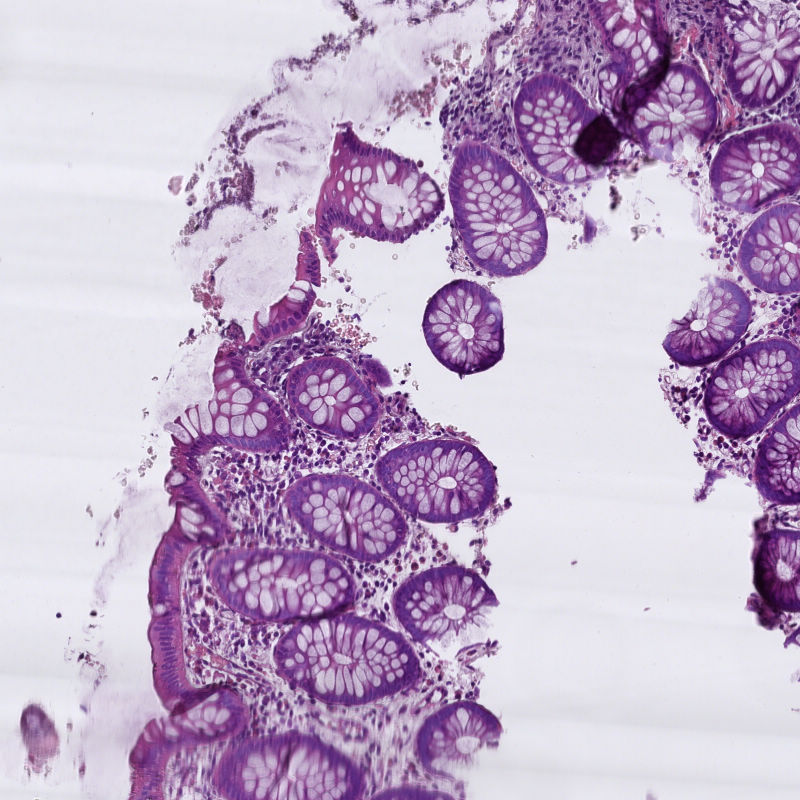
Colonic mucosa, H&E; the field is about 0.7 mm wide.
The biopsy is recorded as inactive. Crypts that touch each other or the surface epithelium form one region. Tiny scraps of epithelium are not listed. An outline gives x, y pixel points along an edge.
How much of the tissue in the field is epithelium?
About 50%.
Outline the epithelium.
513,105 532,167 570,187 601,177 625,143 652,163 672,162 685,143 704,149 721,115 703,75 675,61 663,0 585,0 607,54 594,82 598,108 549,73 527,82
791,127 761,127 731,137 720,148 709,180 716,200 727,210 747,214 799,190 799,138
799,0 769,0 767,14 732,14 717,30 727,85 743,107 768,107 791,88 799,68 799,14 794,10
350,129 335,137 315,225 299,236 295,278 287,294 265,317 254,316 249,335 242,326 229,330 214,360 212,398 206,407 187,407 174,422 179,432 171,436 171,468 164,479 174,518 155,552 148,595 153,681 166,715 145,726 130,753 128,799 167,799 165,777 173,758 238,736 250,721 237,690 223,683 198,687 188,674 182,587 186,561 195,550 211,554 208,575 227,607 255,621 289,627 274,661 291,686 326,704 350,708 412,691 423,674 401,634 355,612 356,582 337,559 310,550 230,546 234,532 202,488 214,448 269,453 289,443 291,423 249,378 246,362 305,321 322,282 319,249 330,258 341,240 334,231 400,244 444,209 441,189 419,165 361,140; excluding 379,169 382,170 385,182 388,187 399,190 407,201 408,205 406,208 402,206 396,211 392,206 385,203 380,197 374,196 371,193 371,190 377,187 380,183 378,175
466,143 455,153 448,184 464,249 476,265 493,276 524,275 543,260 548,249 544,211 529,184 503,156 484,144
799,204 783,203 765,212 741,243 742,271 770,294 799,294
299,365 287,380 288,400 311,427 355,441 377,425 383,414 377,394 347,362 324,356
365,358 362,365 371,379 378,386 384,389 391,387 393,383 391,374 382,362 370,357
458,279 430,299 422,330 438,361 467,376 483,372 501,359 505,350 504,317 498,300 487,288
717,278 706,291 707,309 696,309 678,321 663,346 683,366 721,361 706,382 703,409 722,434 744,439 762,431 799,393 799,349 784,339 769,338 724,360 748,330 753,306 734,281
498,480 490,461 473,445 457,439 422,440 394,448 377,462 375,473 386,496 351,475 315,473 287,492 285,505 317,541 375,564 404,543 409,529 402,509 427,523 454,525 486,512 497,496
799,404 772,427 758,447 755,462 759,491 782,506 799,505
495,593 475,571 449,563 409,578 395,593 392,604 400,623 415,639 438,641 448,634 459,634 474,624 483,610 495,608
774,529 761,538 754,551 754,584 767,605 799,612 799,531
367,783 351,757 319,735 296,729 254,735 227,748 212,777 225,799 360,799
473,701 457,701 441,708 419,729 414,754 430,776 446,781 454,776 453,766 469,763 471,754 461,747 462,741 475,741 477,750 498,743 503,729 501,723
372,798 372,799 455,799 444,792 439,790 430,790 422,787 420,785 402,785 397,787 390,787